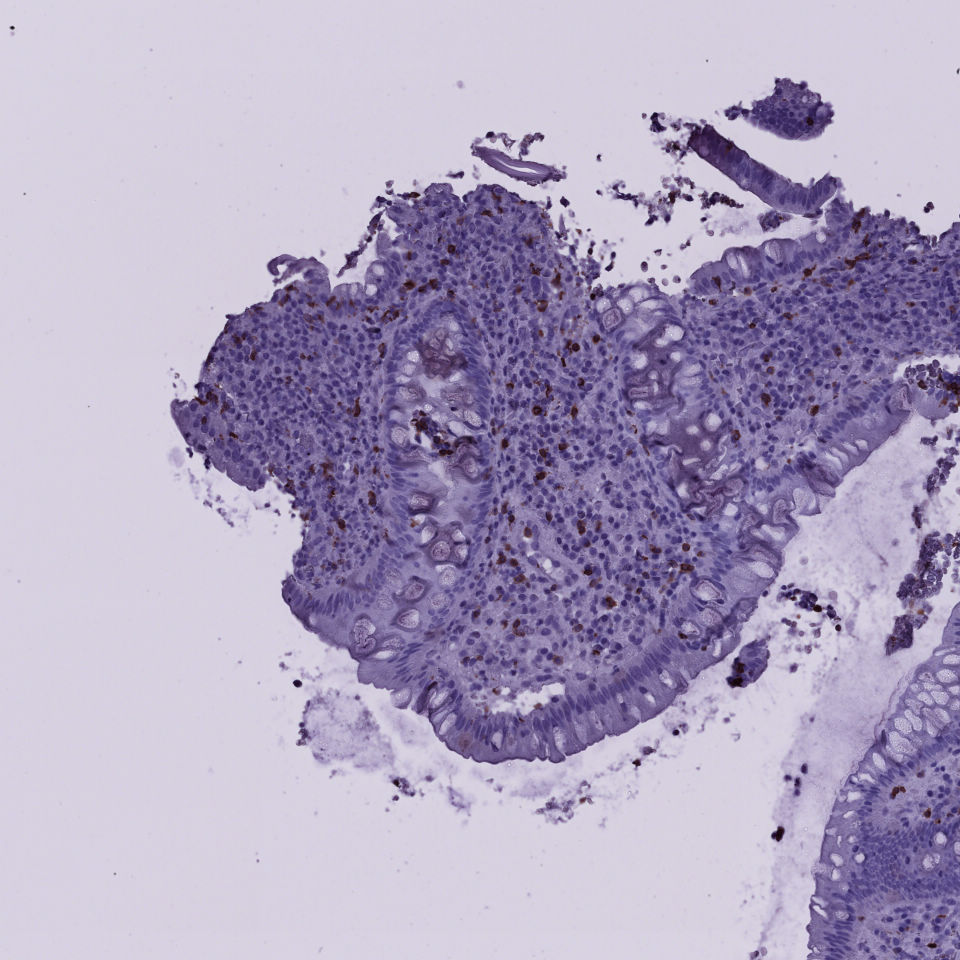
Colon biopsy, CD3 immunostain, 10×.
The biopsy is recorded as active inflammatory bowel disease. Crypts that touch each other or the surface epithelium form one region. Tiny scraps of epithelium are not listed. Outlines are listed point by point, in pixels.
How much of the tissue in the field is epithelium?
About 40%.
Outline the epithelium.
689,124 686,147 739,189 789,215 809,219 824,217 821,225 799,236 777,236 758,245 735,245 726,249 718,259 706,262 691,275 689,281 695,292 727,296 760,284 776,285 831,261 849,244 856,219 838,177 827,174 807,184 793,181 755,159 714,127
755,104 756,124 788,139 817,136 833,116 830,106 804,83 778,79 773,94
412,241 402,233 393,235 387,227 380,229 373,257 360,280 334,284 324,263 314,257 292,254 275,257 267,268 283,280 296,280 310,300 336,320 349,321 373,313 392,298 407,272
959,394 900,378 902,362 881,359 847,387 807,448 762,468 668,294 645,280 600,291 591,315 618,363 620,397 661,483 703,542 701,564 663,627 625,663 568,681 531,711 493,711 472,700 459,662 471,634 461,606 497,496 493,390 477,319 466,304 437,297 393,335 383,365 386,526 378,549 340,586 305,586 288,574 281,597 306,631 349,656 362,685 423,718 450,751 490,766 560,765 660,717 730,658 729,687 757,683 774,634 746,641 745,627 782,574 802,521 819,516 916,415 933,427 956,414
172,403 172,417 190,455 201,454 205,468 214,467 250,491 255,492 265,486 267,477 261,466 233,443 226,428 208,408 193,399 176,399
959,599 834,795 813,869 806,959 858,959 874,916 959,897 959,817 913,820 895,805 905,785 959,751